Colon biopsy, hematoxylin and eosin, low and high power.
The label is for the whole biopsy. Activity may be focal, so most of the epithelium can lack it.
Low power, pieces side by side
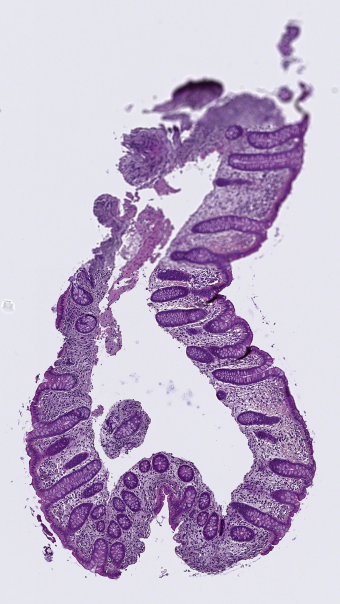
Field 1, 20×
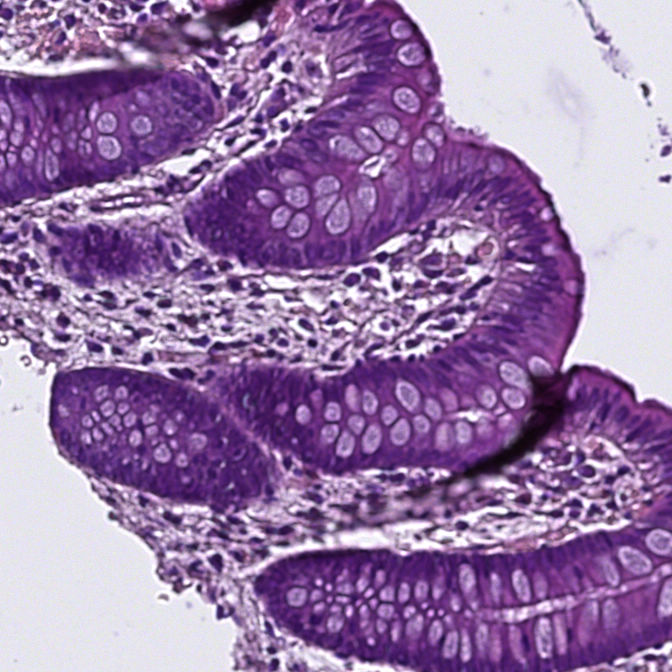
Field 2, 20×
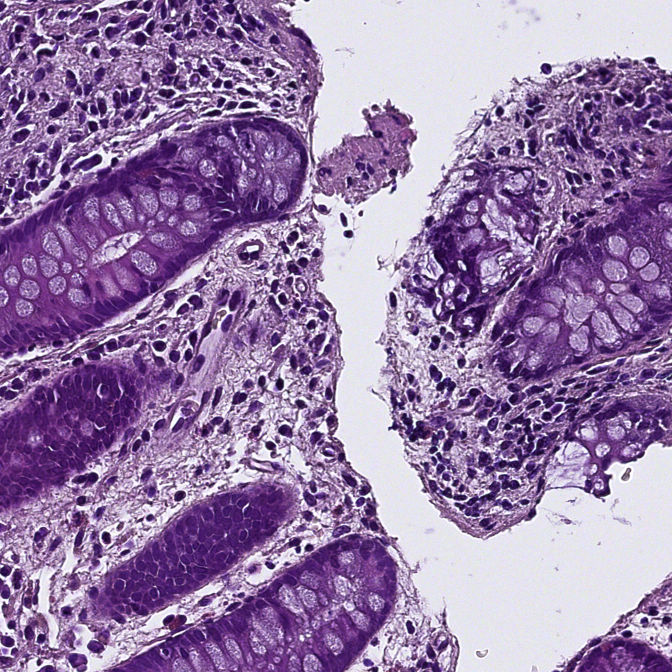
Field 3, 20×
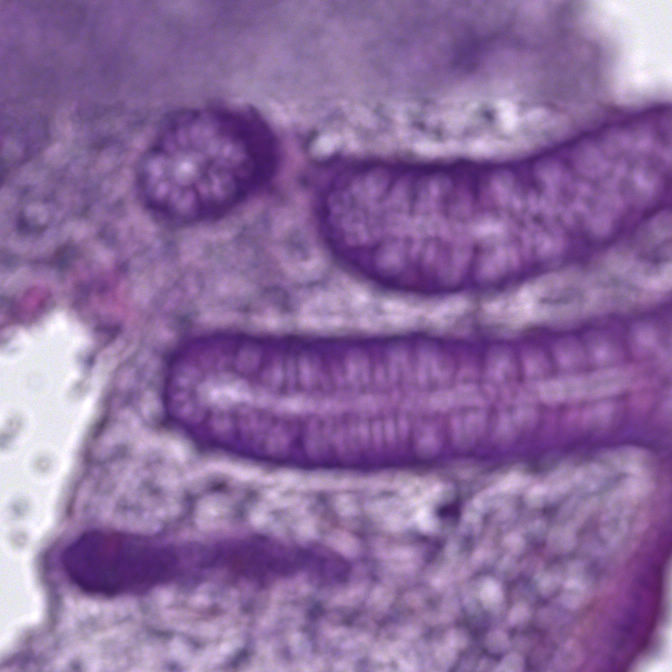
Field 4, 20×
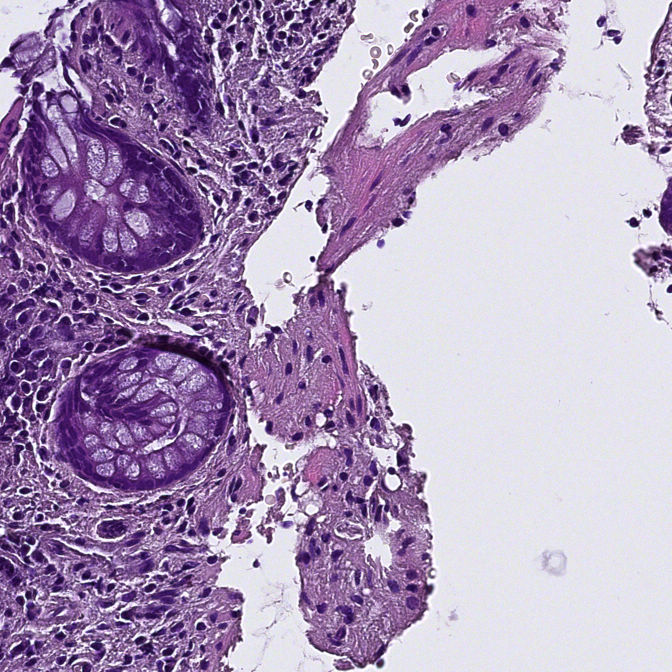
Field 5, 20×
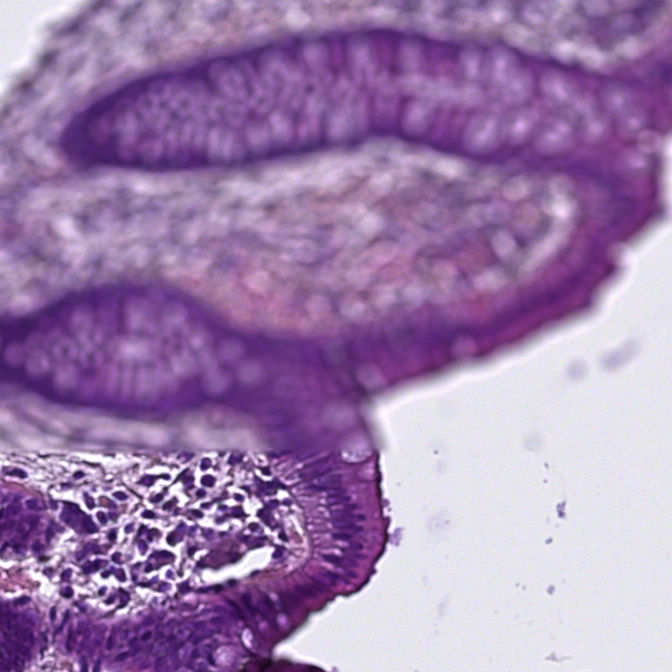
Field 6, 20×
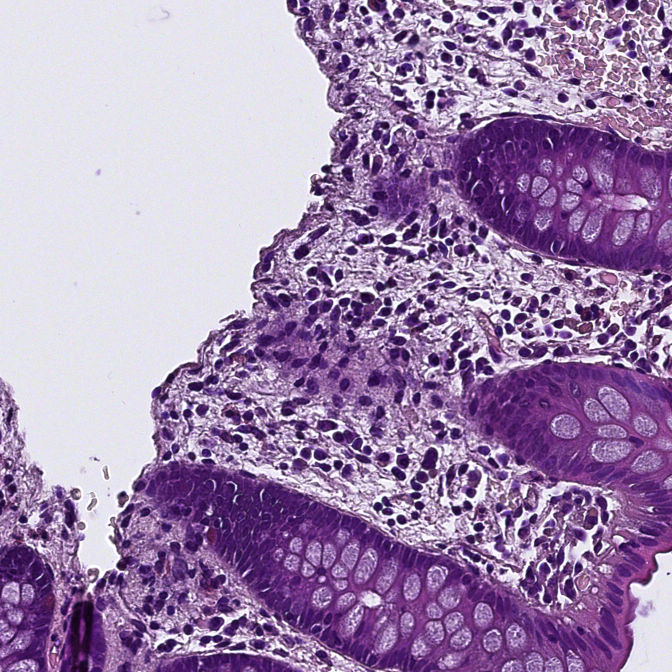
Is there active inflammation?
Colonic mucosa without active inflammation.